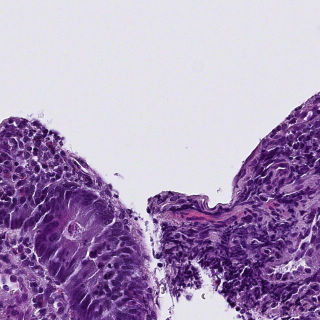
Colonic mucosa, H&E; the field is about 0.3 mm wide.
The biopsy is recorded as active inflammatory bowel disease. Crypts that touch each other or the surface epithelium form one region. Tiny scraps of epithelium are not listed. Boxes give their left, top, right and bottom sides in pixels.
Epithelium:
left=0, top=183, right=154, bottom=319
Epithelium makes up about 25% of the tissue, in 1 region, 1 cut by the border.